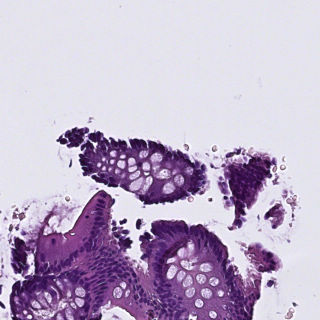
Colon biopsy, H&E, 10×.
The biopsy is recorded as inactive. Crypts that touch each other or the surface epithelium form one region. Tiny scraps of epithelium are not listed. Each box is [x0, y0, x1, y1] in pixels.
Epithelium:
[10, 190, 262, 319]
[80, 136, 206, 205]
[226, 157, 270, 211]
[248, 246, 278, 273]
Epithelium makes up about 65% of the tissue, in 4 regions, 1 cut by the border.